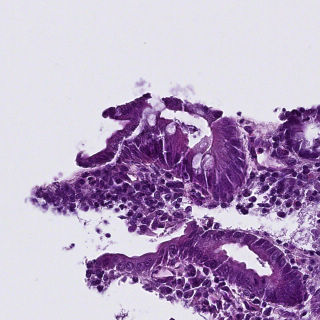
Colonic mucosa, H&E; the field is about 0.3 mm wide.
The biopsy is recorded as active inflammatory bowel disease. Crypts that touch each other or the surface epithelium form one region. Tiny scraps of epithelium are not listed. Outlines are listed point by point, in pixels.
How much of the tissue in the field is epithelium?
About 40%.
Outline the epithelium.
76,157 78,165 86,169 106,163 121,169 155,164 207,190 225,208 244,183 249,167 242,136 233,119 219,110 174,96 154,104 148,93 106,109 103,117 119,122 122,127 100,152; excluding 162,112 165,110 170,110 174,112 184,112 194,118 203,119 206,121 211,134 209,136 202,136 201,130 191,123 186,123 177,118 166,118 162,115
283,108 278,118 279,130 286,146 304,160 319,162 319,135 311,139 307,137 309,127 319,127 319,105 309,109
101,258 102,268 132,277 163,266 197,264 246,292 288,307 299,304 305,292 302,275 268,238 244,230 193,228 142,256 108,253; excluding 223,246 237,245 241,248 247,247 257,256 256,259 260,264 267,264 269,266 271,273 269,275 260,275 254,269 248,268 244,262 237,261 229,256